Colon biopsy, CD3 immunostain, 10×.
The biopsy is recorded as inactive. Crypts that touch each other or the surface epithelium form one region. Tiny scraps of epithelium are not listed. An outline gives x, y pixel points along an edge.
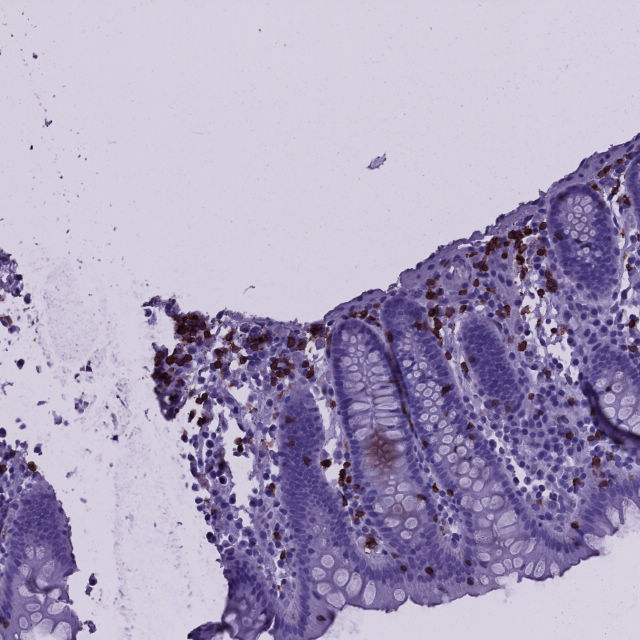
Epithelium:
575,184 551,200 552,239 569,278 596,300 604,300 621,275 616,233 601,196 587,185
639,152 634,158 626,177 626,187 631,197 639,228
639,469 592,482 565,533 541,525 469,420 426,313 396,296 382,311 387,344 348,320 333,331 327,353 360,509 392,554 372,557 357,546 321,463 319,407 309,391 294,389 280,415 278,457 295,599 283,606 257,566 233,553 224,563 221,620 188,637 317,639 350,607 385,613 409,602 435,607 493,591 511,576 541,582 598,556 604,541 639,513; excluding 412,428 419,437 426,460 440,485 453,502 459,516 461,526 461,544 457,549 448,542 441,532 437,506 414,451 414,442 411,433
472,315 459,331 464,357 481,391 506,412 516,411 523,396 506,348 488,321
604,346 591,355 581,390 596,422 639,456 639,371 624,354
47,484 36,485 23,496 9,531 0,589 0,639 24,639 38,628 47,634 68,629 73,636 78,631 78,618 67,604 67,583 75,569 71,531
Epithelium makes up about 45% of the tissue, in 6 regions, 4 cut by the border.